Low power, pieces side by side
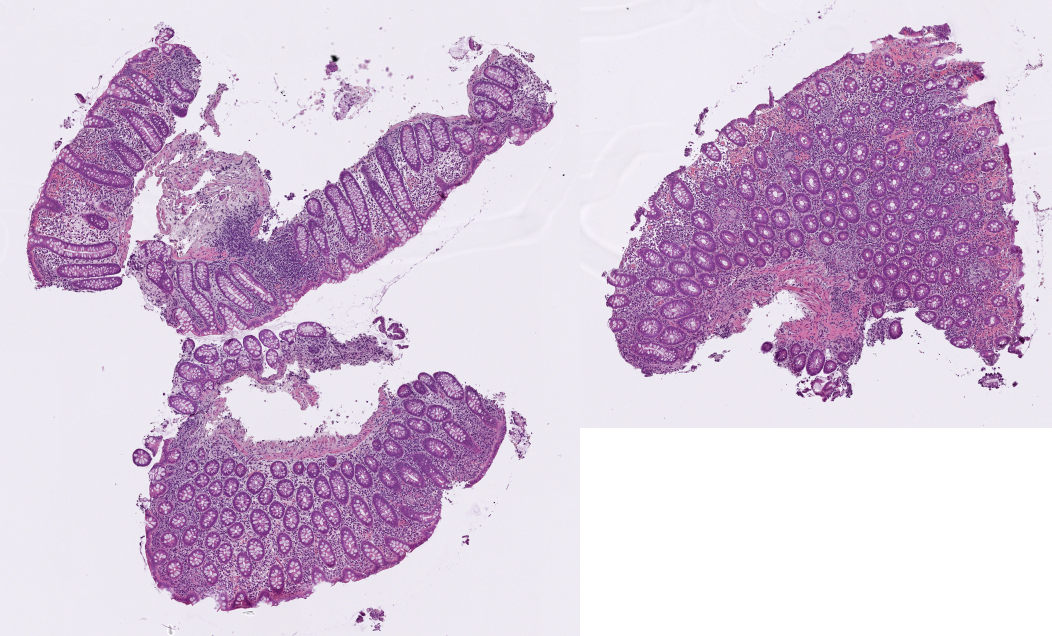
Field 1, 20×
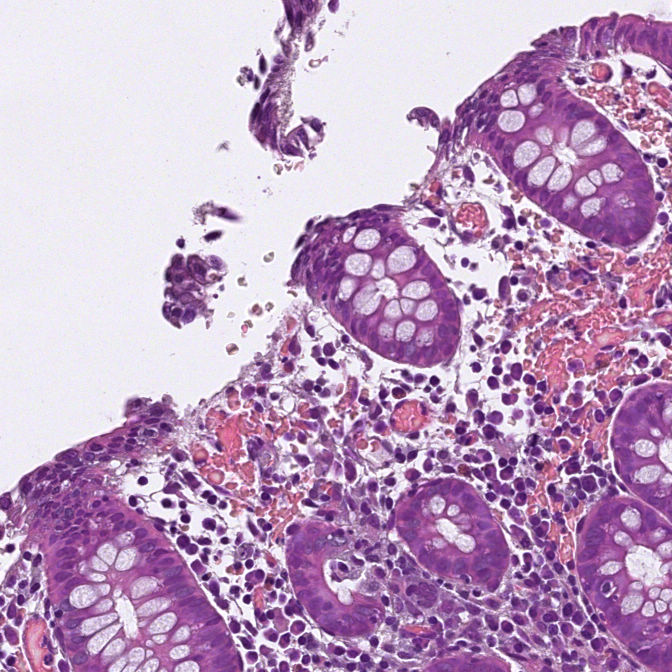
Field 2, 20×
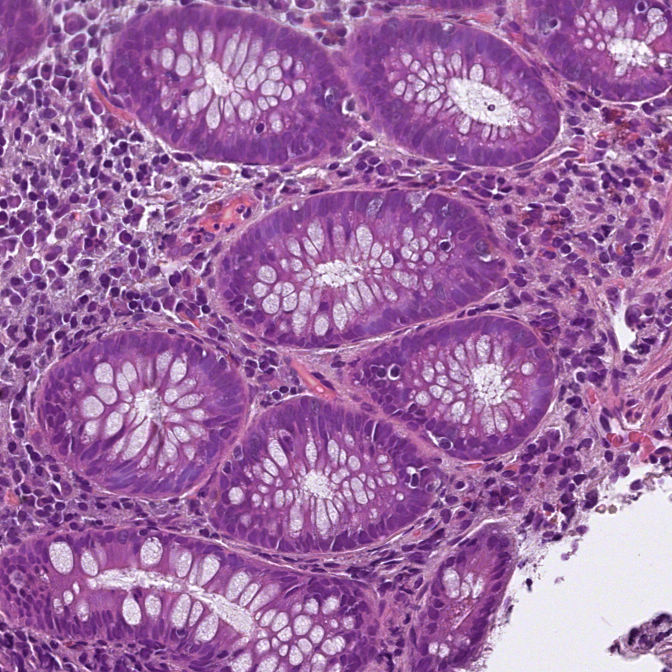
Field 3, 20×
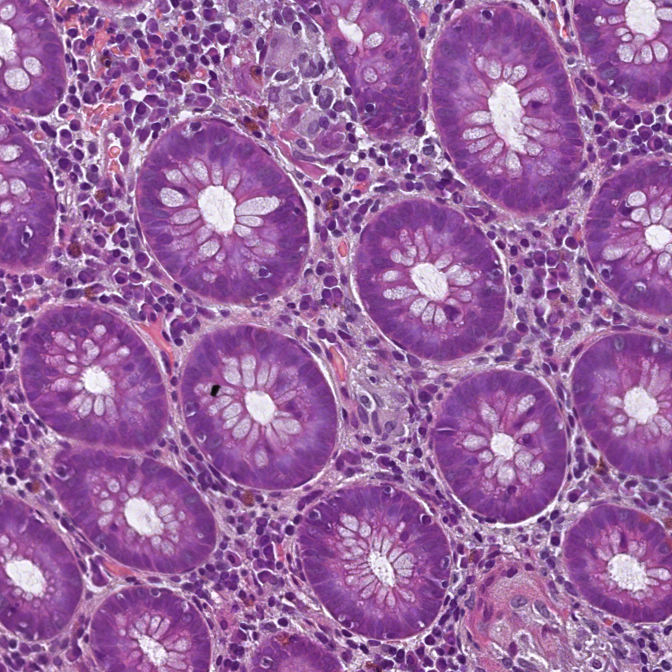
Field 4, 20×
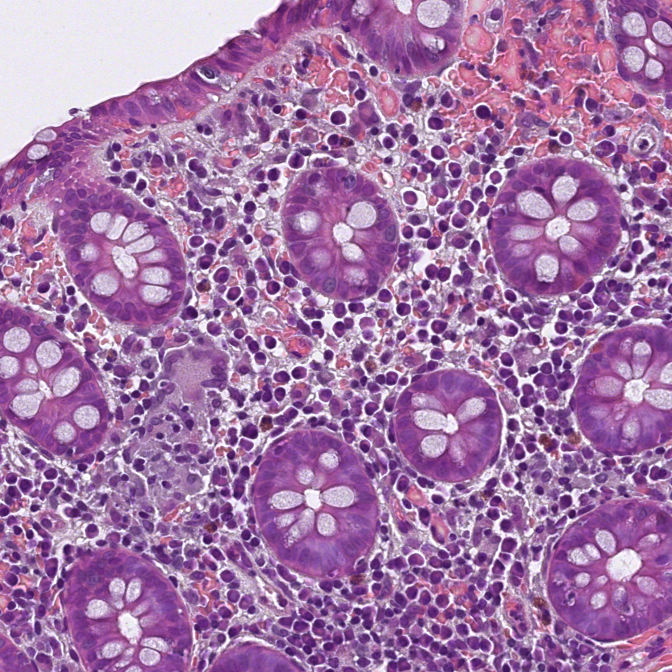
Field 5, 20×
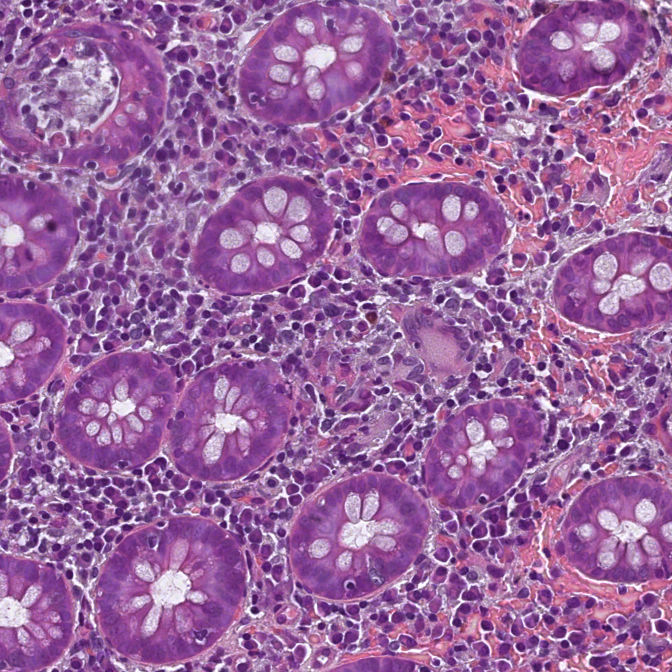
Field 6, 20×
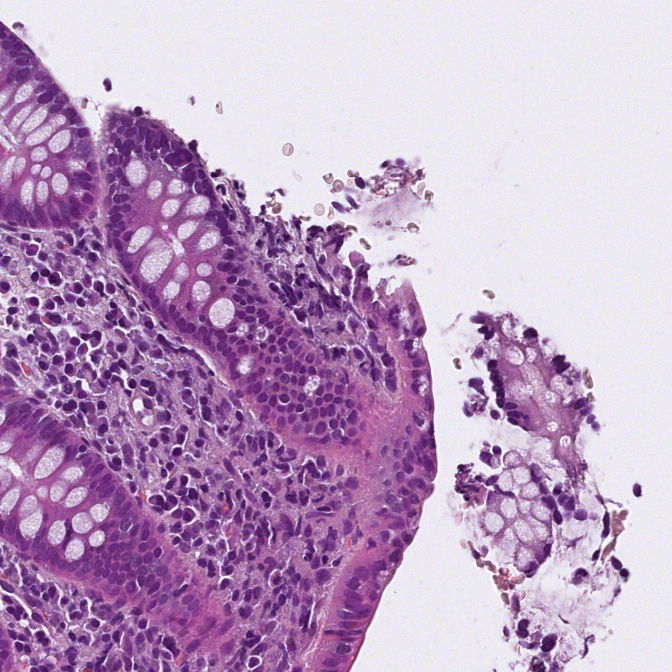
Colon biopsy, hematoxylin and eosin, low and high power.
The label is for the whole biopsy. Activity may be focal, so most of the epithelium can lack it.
Inactive: the epithelium is free of neutrophils.